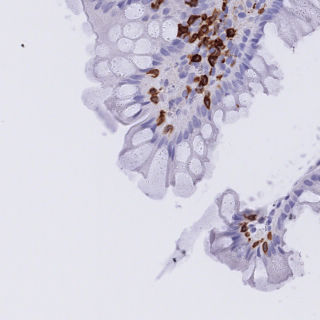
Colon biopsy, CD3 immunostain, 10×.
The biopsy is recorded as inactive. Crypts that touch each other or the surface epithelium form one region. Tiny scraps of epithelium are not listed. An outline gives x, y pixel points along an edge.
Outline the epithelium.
78,0 95,36 87,72 109,94 93,111 110,130 128,127 119,164 142,177 139,189 154,200 169,187 176,196 191,196 209,175 221,125 248,108 244,98 253,98 258,86 278,78 279,66 264,55 266,27 291,50 319,28 319,0 272,0 235,69 177,127 156,108 150,85 185,52 214,0
319,169 294,185 285,198 272,232 263,239 255,239 250,233 251,224 261,217 262,210 248,207 231,188 215,199 221,225 213,228 207,237 211,257 231,271 240,272 243,282 259,291 280,288 292,280 300,254 287,246 286,225 295,222 305,208 319,216
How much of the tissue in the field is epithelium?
About 70%.